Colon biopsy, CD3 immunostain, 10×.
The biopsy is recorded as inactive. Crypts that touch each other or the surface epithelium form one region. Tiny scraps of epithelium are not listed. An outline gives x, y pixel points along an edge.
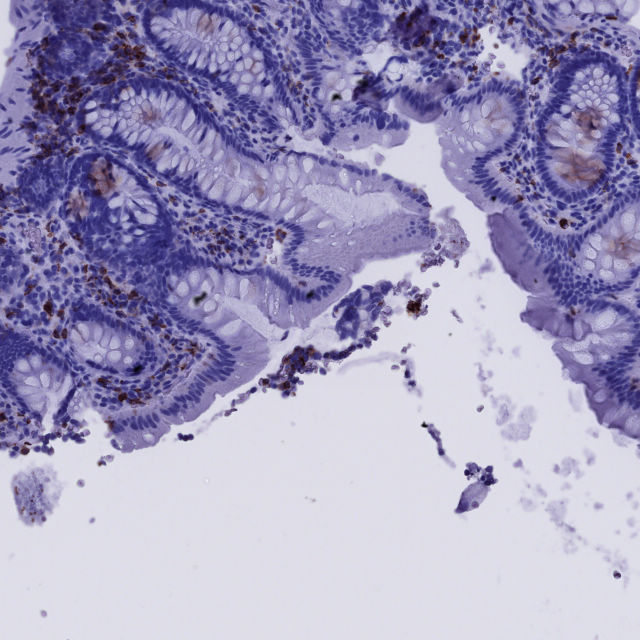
Epithelium makes up about 60% of the tissue, in 11 regions, 7 cut by the border.
Epithelium:
(98, 0) (52, 1) (49, 14) (57, 31) (45, 41) (40, 58) (43, 72) (52, 76) (71, 76) (85, 69) (92, 47) (83, 30) (97, 20)
(427, 195) (360, 163) (295, 149) (250, 150) (158, 77) (138, 75) (85, 95) (76, 119) (87, 136) (129, 152) (210, 208) (279, 226) (281, 261) (293, 275) (240, 269) (187, 249) (167, 258) (173, 224) (148, 180) (111, 153) (78, 159) (65, 209) (75, 240) (114, 269) (157, 263) (152, 303) (212, 345) (174, 395) (104, 418) (120, 451) (155, 446) (252, 380) (270, 358) (267, 330) (307, 326) (367, 263) (427, 249) (437, 237)
(145, 7) (145, 36) (171, 64) (220, 89) (271, 134) (298, 131) (300, 116) (278, 64) (245, 15) (204, 0) (154, 0)
(308, 0) (325, 31) (305, 31) (298, 49) (322, 143) (344, 151) (400, 145) (408, 126) (389, 105) (433, 125) (445, 175) (486, 214) (510, 277) (536, 297) (528, 319) (554, 340) (598, 421) (639, 446) (639, 314) (600, 296) (623, 293) (639, 277) (639, 185) (581, 232) (544, 226) (496, 166) (526, 127) (517, 81) (493, 78) (468, 91) (443, 74) (419, 82) (387, 66) (375, 72) (359, 59) (380, 38) (379, 1)
(639, 60) (629, 86) (605, 53) (572, 60) (557, 73) (536, 123) (535, 166) (548, 199) (582, 203) (609, 180) (628, 112) (639, 132)
(538, 0) (560, 23) (609, 20) (627, 24) (639, 11) (639, 0)
(0, 238) (0, 291) (6, 291) (24, 279) (27, 268) (21, 257)
(52, 164) (26, 167) (15, 184) (17, 196) (38, 211) (46, 210) (54, 204) (63, 186) (65, 173) (60, 167)
(0, 327) (0, 381) (14, 403) (38, 421) (52, 415) (51, 439) (62, 425) (78, 427) (78, 413) (90, 396) (73, 370) (25, 332)
(73, 307) (64, 339) (79, 361) (123, 377) (141, 376) (155, 367) (159, 353) (147, 334) (88, 303)
(405, 283) (383, 280) (357, 289) (345, 300) (343, 311) (334, 327) (341, 341) (357, 341) (374, 335) (376, 322) (387, 321) (396, 315) (397, 311) (388, 299) (393, 294) (403, 292)